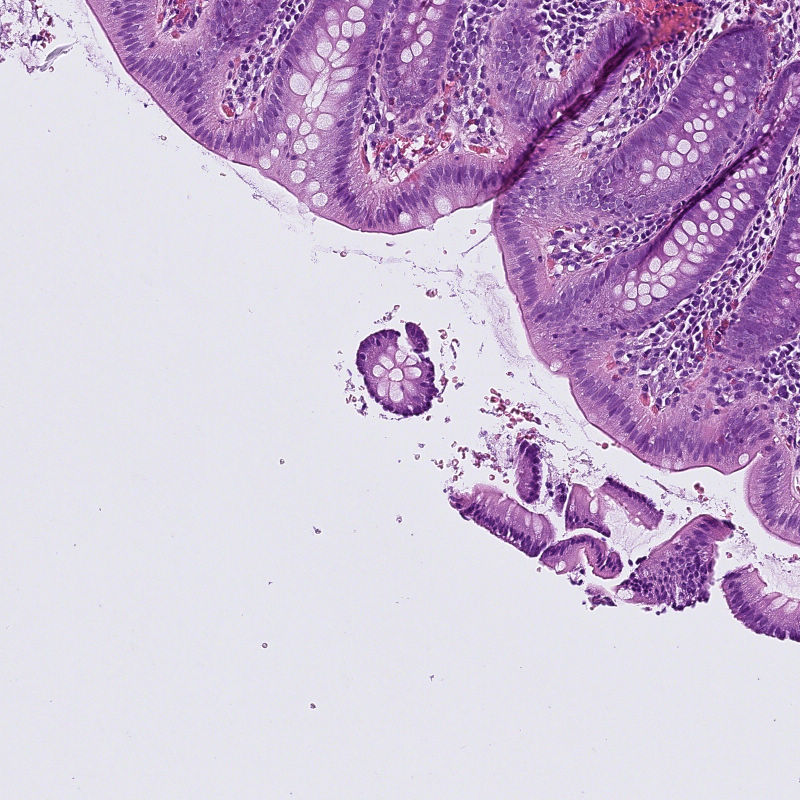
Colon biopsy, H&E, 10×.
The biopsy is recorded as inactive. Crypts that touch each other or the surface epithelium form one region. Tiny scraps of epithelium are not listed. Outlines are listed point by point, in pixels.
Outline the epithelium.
(85, 0) (127, 73) (186, 134) (227, 160) (257, 169) (300, 201) (324, 195) (325, 204) (313, 210) (355, 231) (398, 235) (492, 201) (489, 222) (529, 344) (554, 375) (568, 379) (593, 424) (664, 470) (708, 467) (731, 474) (746, 469) (746, 499) (770, 534) (799, 547) (791, 457) (762, 414) (741, 408) (715, 424) (652, 415) (606, 369) (610, 342) (670, 312) (705, 283) (764, 206) (799, 128) (799, 61) (777, 77) (740, 156) (654, 240) (557, 285) (547, 278) (533, 231) (536, 222) (564, 215) (650, 211) (697, 187) (736, 140) (758, 98) (769, 48) (762, 23) (749, 20) (716, 35) (657, 116) (595, 172) (570, 173) (553, 158) (567, 144) (572, 123) (598, 99) (612, 99) (623, 68) (650, 46) (650, 36) (639, 18) (618, 15) (600, 26) (569, 71) (548, 79) (537, 75) (533, 6) (518, 1) (494, 37) (496, 89) (509, 148) (501, 158) (437, 157) (404, 180) (377, 188) (365, 179) (356, 157) (358, 121) (391, 0) (315, 0) (281, 54) (261, 103) (230, 120) (220, 113) (213, 72) (257, 36) (282, 0) (215, 0) (200, 36) (181, 45) (159, 39) (159, 0)
(464, 0) (403, 0) (387, 43) (381, 88) (391, 112) (404, 120) (437, 95)
(799, 176) (776, 246) (727, 335) (726, 353) (747, 365) (799, 330)
(412, 323) (404, 327) (408, 352) (398, 344) (399, 330) (383, 329) (367, 337) (356, 355) (357, 369) (371, 398) (384, 410) (405, 418) (428, 411) (437, 396) (435, 368) (424, 354) (429, 350) (428, 338)
(453, 497) (455, 507) (463, 516) (526, 555) (537, 557) (551, 569) (564, 574) (577, 571) (584, 556) (593, 572) (602, 579) (614, 579) (622, 572) (624, 564) (621, 556) (604, 541) (589, 534) (556, 540) (556, 530) (551, 521) (542, 513) (530, 509) (540, 496) (543, 477) (541, 453) (533, 443) (520, 440) (516, 444) (513, 461) (516, 465) (518, 500) (482, 485) (476, 486) (470, 493) (458, 493)
(553, 502) (567, 527) (591, 529) (601, 535) (609, 532) (605, 517) (611, 509) (610, 502) (621, 507) (633, 524) (648, 530) (656, 528) (663, 516) (645, 495) (611, 477) (593, 491) (580, 484) (565, 488)
(733, 522) (708, 514) (691, 520) (646, 557) (640, 558) (619, 584) (620, 589) (629, 591) (635, 603) (668, 605) (680, 612) (686, 607) (707, 602) (710, 597) (708, 585) (712, 582) (717, 542) (731, 534)
(724, 576) (721, 588) (726, 602) (747, 628) (761, 635) (799, 643) (799, 600) (785, 598) (779, 592) (764, 592) (766, 583) (758, 571) (749, 566) (734, 569)
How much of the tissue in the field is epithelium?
About 60%.